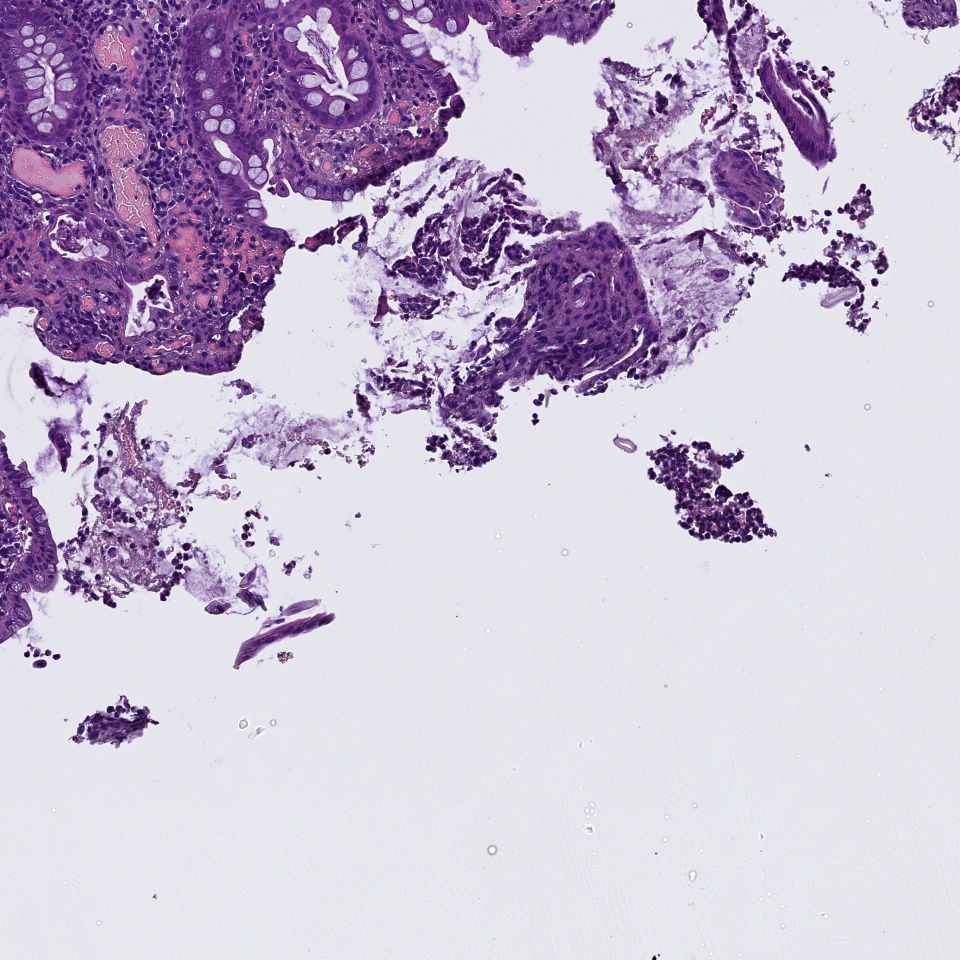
Colon biopsy, H&E, 10×.
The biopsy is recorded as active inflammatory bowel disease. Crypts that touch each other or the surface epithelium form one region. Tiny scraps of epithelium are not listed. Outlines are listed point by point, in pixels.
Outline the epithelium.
0,0 0,63 12,91 6,120 34,141 60,142 86,99 79,47 38,0
194,145 217,181 232,221 286,252 295,246 290,234 266,222 268,212 260,191 267,184 272,194 284,198 292,190 309,200 352,201 369,186 384,186 400,168 432,158 448,140 448,122 461,117 465,103 455,79 407,19 452,38 473,20 485,28 495,47 522,57 545,36 570,44 592,38 611,9 558,9 518,33 483,0 375,0 378,18 397,51 436,92 441,107 436,132 429,145 355,178 326,180 306,163 281,123 244,118 231,64 230,33 235,27 275,24 278,53 287,69 286,86 293,101 316,123 347,130 375,112 382,94 372,51 353,25 348,0 230,0 223,11 196,16 185,31 181,78; excluding 305,17 309,17 312,21 318,22 320,18 324,16 326,22 332,27 338,37 337,57 341,63 347,82 346,92 344,94 332,93 326,88 326,86 332,82 326,71 308,52 298,47 299,41 302,37 299,25
712,0 707,11 706,26 708,30 713,31 718,37 723,34 727,20 723,0
764,58 757,71 760,84 795,146 815,165 832,161 836,147 830,123 817,98 784,60 774,64
46,219 33,246 37,262 83,277 101,277 119,301 115,344 140,347 153,339 170,339 184,328 190,311 184,278 167,260 148,259 135,266 126,259 116,232 73,206 63,206; excluding 163,276 167,280 173,310 170,312 150,306 148,319 154,323 154,327 150,331 144,330 139,335 128,336 125,327 133,297 130,286 148,281 156,274; excluding 66,256 67,251 74,253 81,247 77,241 82,237 91,238 92,242 96,246 98,242 104,244 108,251 106,254 99,258 98,257 72,258
628,249 615,265 629,301 632,319 642,329 644,341 640,348 631,356 608,371 584,381 577,388 576,391 583,394 591,391 598,382 617,379 622,373 636,365 649,348 660,339 661,330 650,310 644,283 635,265 632,252
722,151 712,163 711,174 718,194 729,201 729,217 750,227 780,223 783,183 737,149
0,289 0,310 19,307 37,311 45,309 44,303 31,295 10,289
244,346 239,343 229,352 224,354 186,360 182,366 187,371 207,376 228,373 232,371 241,360
0,429 0,473 13,490 30,528 30,545 6,583 9,609 0,622 1,643 31,622 29,596 50,591 60,573 58,548 47,514 33,494 33,477 25,463 16,465 10,459 4,441 6,435
332,617 330,615 316,615 308,619 286,624 247,640 242,645 235,662 236,668 239,668 244,662 254,658 267,646 286,638 294,638 301,634 309,633 325,626 332,620
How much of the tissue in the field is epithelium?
About 20%.